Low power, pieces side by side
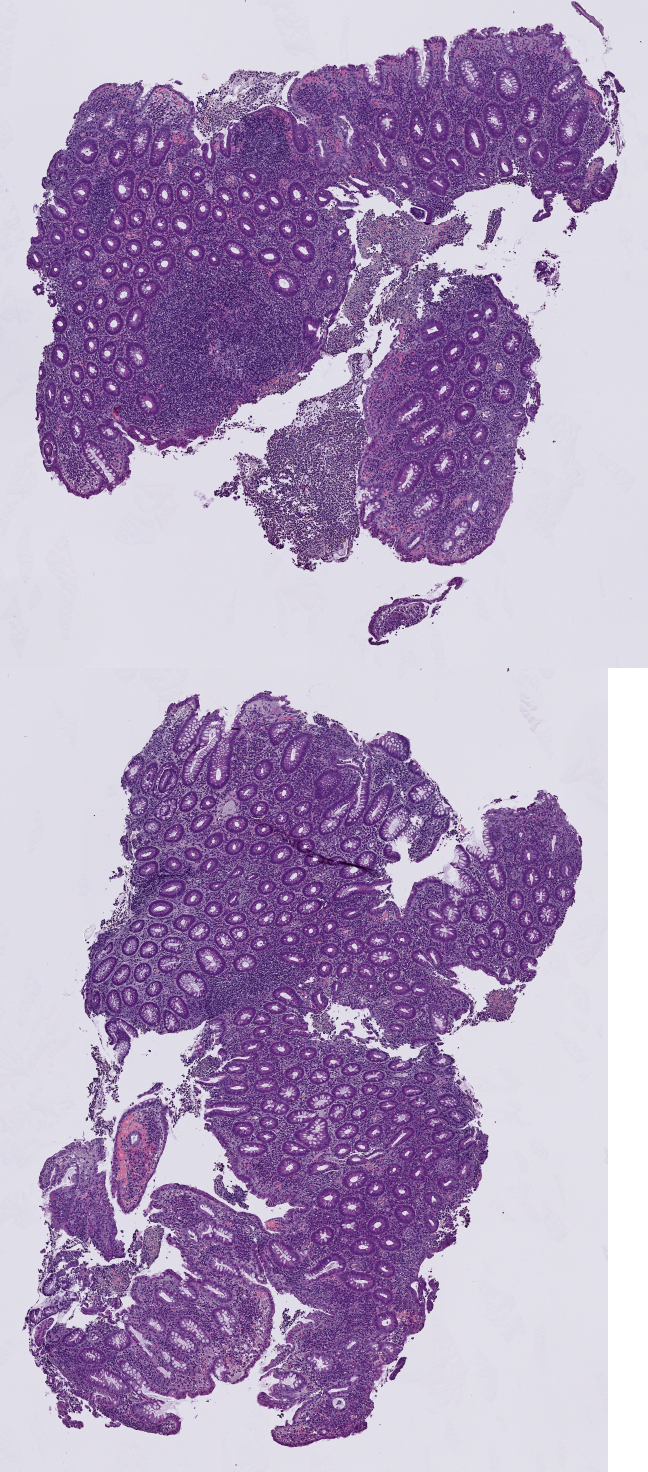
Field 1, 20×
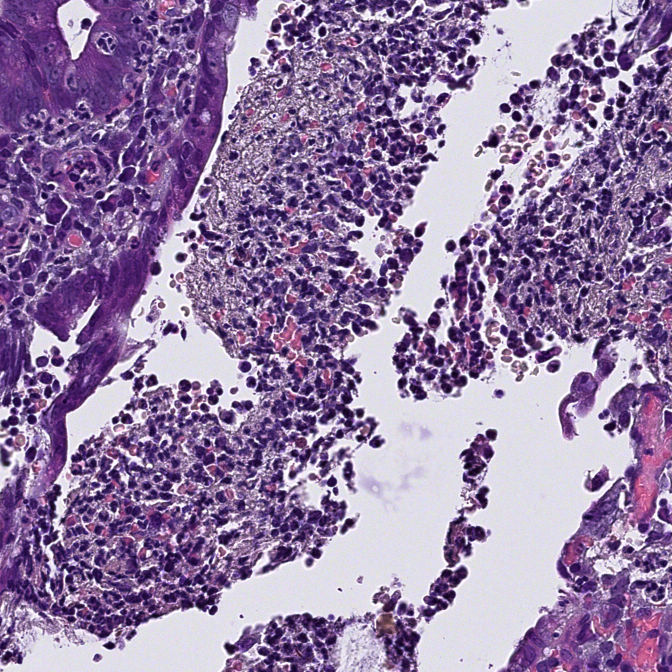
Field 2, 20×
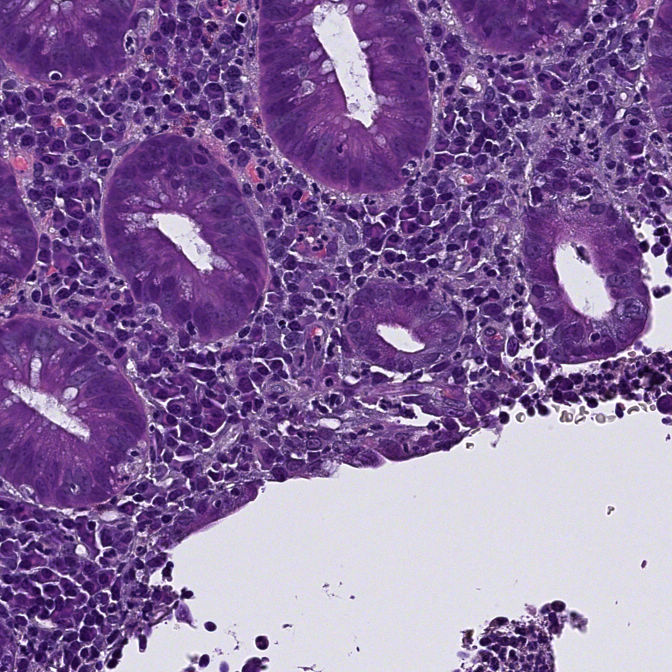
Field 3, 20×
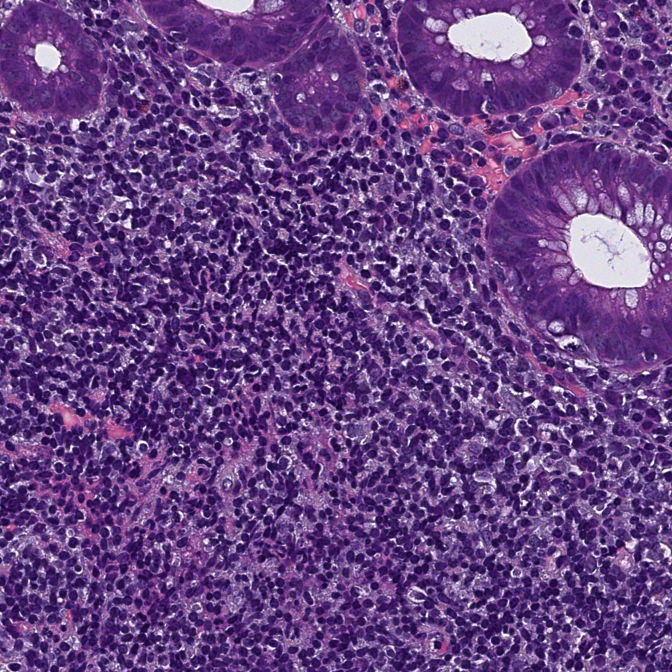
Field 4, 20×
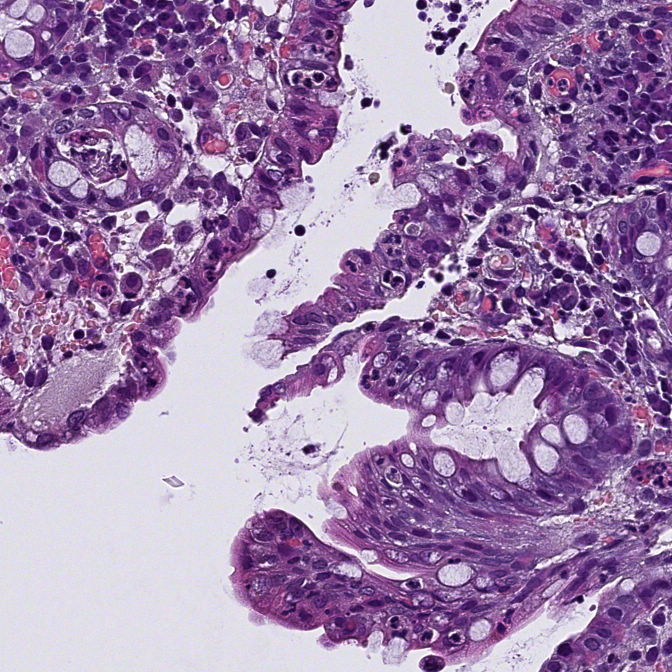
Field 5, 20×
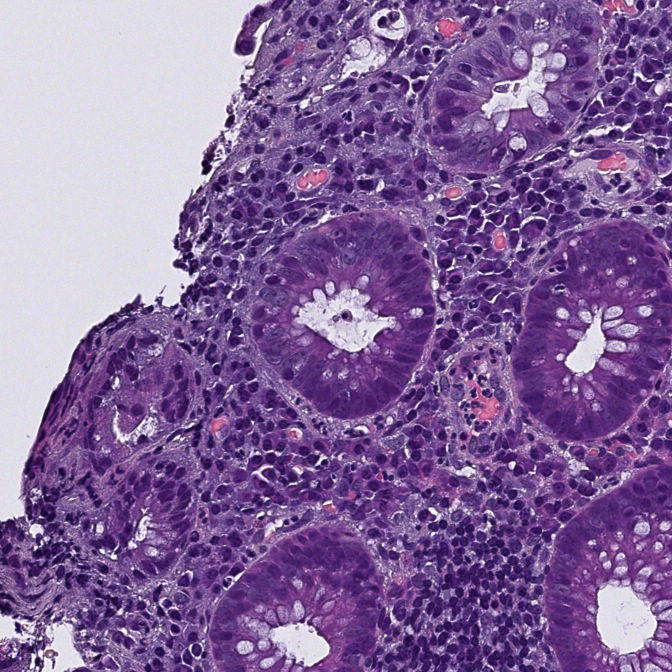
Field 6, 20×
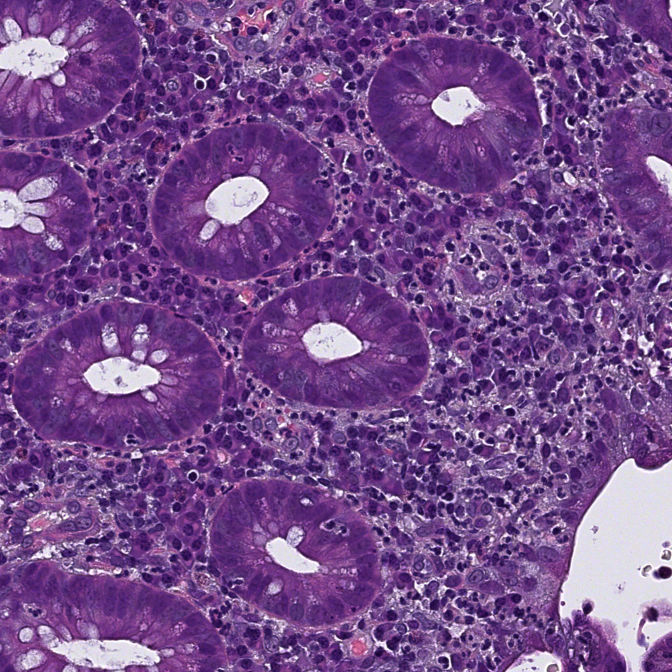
Endoscopic colon biopsy, H&E.
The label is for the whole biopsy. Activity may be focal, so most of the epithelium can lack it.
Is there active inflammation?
Active colitis: neutrophils are present within the epithelium.